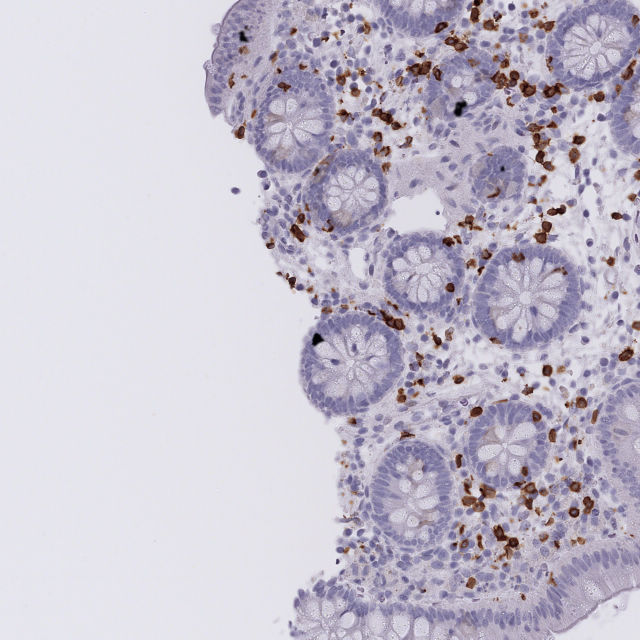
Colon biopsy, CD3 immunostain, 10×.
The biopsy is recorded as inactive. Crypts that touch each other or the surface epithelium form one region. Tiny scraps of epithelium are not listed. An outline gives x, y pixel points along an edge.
Epithelium makes up about 45% of the tissue, in 12 regions, 4 cut by the border.
Epithelium:
279,0 238,0 217,27 210,58 203,66 203,96 211,117 228,113 241,74 267,44
282,70 273,78 252,121 249,141 257,157 282,176 315,170 305,202 314,223 340,237 366,232 389,204 386,168 368,149 348,149 327,157 337,124 334,93 312,71
370,0 387,23 412,40 428,40 443,33 462,15 468,0
495,55 464,51 438,63 424,90 429,113 440,121 453,122 487,105 499,88 502,72
595,0 560,19 546,45 545,65 564,88 588,90 633,63 613,95 608,127 622,153 639,159 639,62 633,63 639,51 639,10 628,0
405,235 384,254 385,293 409,314 443,317 467,277 464,250 453,238 435,231
509,145 494,149 469,170 468,182 478,201 497,205 514,199 522,192 525,165 523,154
560,248 509,246 487,266 472,306 476,327 491,343 511,352 532,352 550,346 578,320 582,275
639,382 606,399 598,411 594,436 602,467 614,485 611,494 625,519 624,538 580,547 565,556 525,599 454,606 376,602 343,584 319,580 301,588 292,602 291,638 555,639 610,600 638,591
365,312 323,319 304,342 298,370 302,388 327,418 364,416 393,391 405,371 401,338
408,440 390,448 371,476 371,518 397,546 426,550 449,530 456,508 456,483 437,446
524,401 493,402 472,421 465,459 477,480 491,491 520,488 536,478 548,462 549,429 541,415